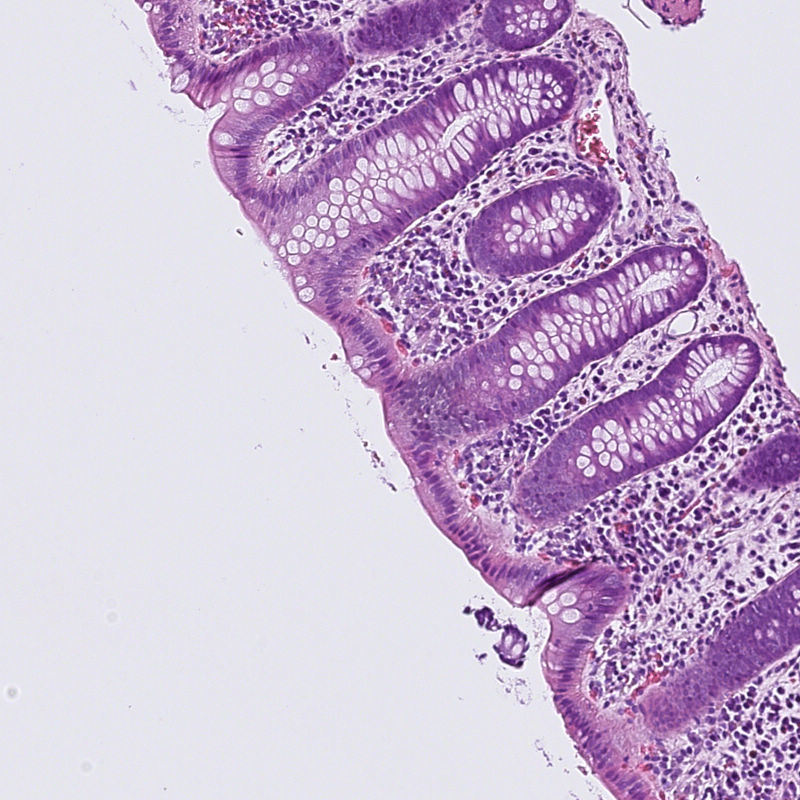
Colonic mucosa, H&E; the field is about 0.7 mm wide.
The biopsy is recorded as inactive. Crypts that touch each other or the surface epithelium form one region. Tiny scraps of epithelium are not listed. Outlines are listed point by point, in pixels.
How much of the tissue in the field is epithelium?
About 50%.
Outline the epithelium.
134,0 176,92 200,109 225,105 209,134 214,169 298,301 333,328 354,374 379,394 388,435 427,514 499,595 545,614 543,674 578,752 616,799 658,799 631,759 634,725 601,712 584,689 595,643 628,598 626,577 589,562 559,569 511,555 501,530 462,498 450,463 467,439 530,414 590,363 696,300 707,260 687,245 638,250 537,299 451,361 411,366 356,305 362,269 500,152 564,121 578,97 573,72 544,56 493,62 303,170 273,177 261,166 267,135 344,77 352,60 342,41 304,32 220,63 197,49 179,0; excluding 672,278 671,285 649,293 640,295 636,294 636,289 650,276 658,274 662,271 668,272; excluding 471,115 473,118 455,135 446,148 442,148 440,145 440,140 443,137 447,128 457,118 461,117 464,113
464,0 410,0 370,14 358,23 353,46 363,55 387,56 426,43 457,22
482,30 495,47 508,52 529,50 563,27 572,14 573,0 491,0
615,190 595,179 565,177 507,194 474,220 465,238 467,254 492,276 548,269 596,235 615,206
756,343 738,334 701,337 650,383 583,415 521,479 518,512 538,526 555,525 612,488 689,452 755,381 763,362; excluding 733,365 720,382 711,387 704,388 701,393 695,391 695,382 712,363 717,360 729,360
799,436 779,434 744,461 731,479 731,487 743,493 799,481
799,567 752,601 700,661 649,693 638,706 649,731 668,736 799,645